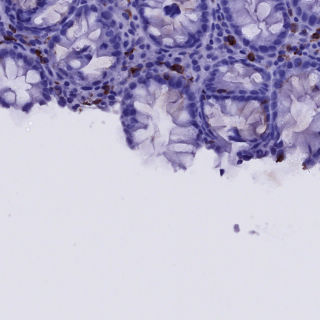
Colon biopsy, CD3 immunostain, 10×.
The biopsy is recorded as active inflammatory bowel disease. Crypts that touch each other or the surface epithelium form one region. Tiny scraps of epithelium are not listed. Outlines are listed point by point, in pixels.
Epithelium:
1,49 0,106 21,113 46,106 53,88 40,63 23,52
4,0 19,28 47,37 48,56 69,79 97,87 117,73 124,59 122,36 109,11 77,0
124,90 120,122 127,145 174,170 190,168 204,148 223,156 238,144 278,163 295,155 306,169 319,162 317,62 285,59 271,93 269,75 238,57 213,67 200,96 185,77 147,73
135,0 142,28 158,48 184,51 198,45 209,29 209,0
221,0 228,25 250,49 269,53 286,39 291,19 284,0
291,0 296,14 303,21 312,27 319,27 319,0
Epithelium makes up about 70% of the tissue, in 6 regions, 6 cut by the border.